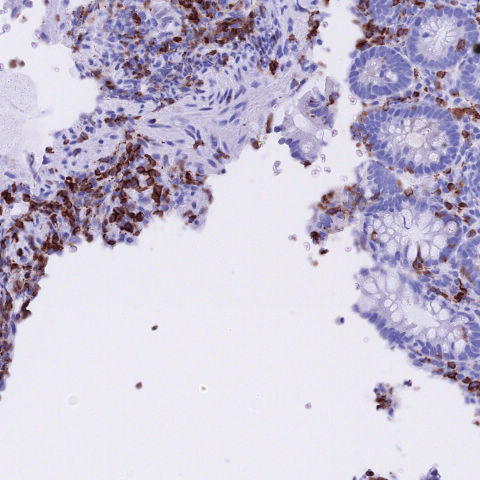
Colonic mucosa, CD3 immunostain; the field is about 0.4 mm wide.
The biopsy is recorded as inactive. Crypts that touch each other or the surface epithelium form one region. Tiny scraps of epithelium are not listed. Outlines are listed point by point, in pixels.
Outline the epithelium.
330,80 322,92 314,88 297,102 296,110 287,113 283,121 273,128 274,133 280,134 280,141 288,147 291,156 306,167 320,156 326,145 324,131 334,129 339,93
398,52 374,46 358,54 346,78 351,92 361,100 375,100 406,88 412,80 412,70
371,107 350,127 369,157 355,170 369,206 355,231 355,246 373,261 359,273 360,299 354,310 384,339 412,352 473,361 479,357 479,322 444,292 413,276 448,262 461,241 462,223 405,190 395,175 425,177 447,169 460,147 455,114 427,103; excluding 404,304 412,303 414,307 428,311 439,325 437,327 427,327 422,325 417,331 415,331 414,326 408,322 408,317 403,309
362,5 363,14 374,22 393,24 404,17 404,4 400,0 365,0
425,10 409,28 409,57 425,70 448,70 460,63 460,86 470,99 479,104 479,24 476,15 448,6
470,240 462,246 459,256 459,265 462,275 479,294 479,237
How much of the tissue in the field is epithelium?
About 30%.